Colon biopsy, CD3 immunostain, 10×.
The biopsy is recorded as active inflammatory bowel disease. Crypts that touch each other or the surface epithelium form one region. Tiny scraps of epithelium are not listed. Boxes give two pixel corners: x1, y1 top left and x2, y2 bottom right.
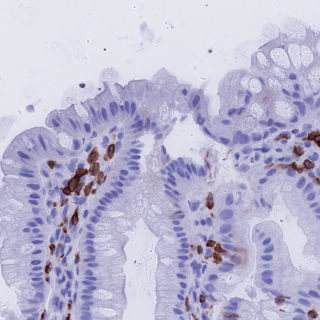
Epithelium:
x1=0 y1=27 x2=319 y2=319
x1=199 y1=163 x2=319 y2=319
Epithelium makes up about 80% of the tissue, in 2 regions, 2 cut by the border.